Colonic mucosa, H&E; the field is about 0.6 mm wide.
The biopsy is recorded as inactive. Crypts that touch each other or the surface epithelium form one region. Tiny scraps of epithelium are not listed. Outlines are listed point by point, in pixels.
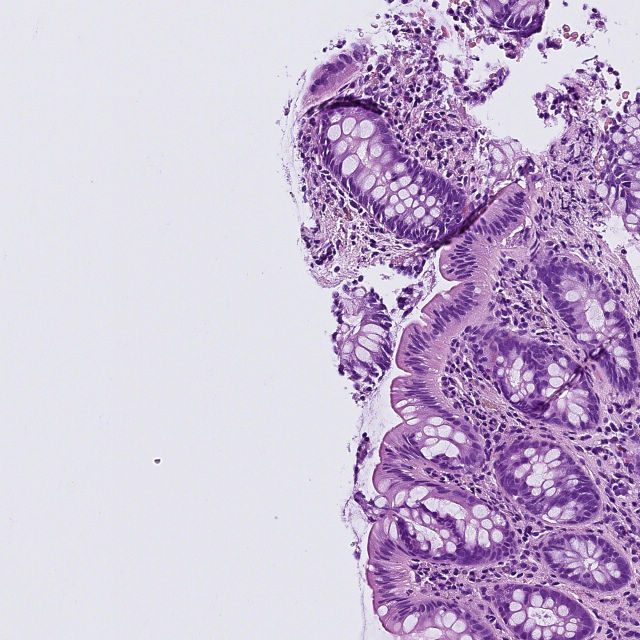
Epithelium:
368,49 358,43 333,55 313,73 306,97 317,100 346,82 366,62
340,97 320,115 316,145 323,164 395,236 438,252 441,275 456,282 425,304 397,346 392,318 374,288 349,280 331,294 337,325 329,337 337,373 353,383 353,397 371,399 393,364 404,372 390,387 390,404 401,421 379,447 372,476 375,496 366,509 371,524 366,580 373,610 394,639 497,639 471,610 415,594 407,561 479,567 518,551 516,534 495,504 426,479 418,468 456,472 480,460 479,437 440,396 438,375 450,339 483,311 492,251 525,223 543,172 514,140 488,142 484,155 490,174 507,184 489,210 478,215 458,188 402,150 374,103
479,0 489,26 518,43 541,30 550,6 549,0
639,96 604,121 594,135 597,154 587,165 590,189 629,231 639,228
432,254 417,249 412,253 395,257 391,261 390,267 399,275 416,279 423,272 427,261 432,258
413,283 403,287 395,299 396,306 402,312 404,318 410,315 424,299 423,293 419,291
489,334 482,361 506,401 545,425 578,434 597,427 602,409 592,377 570,355 504,330
541,268 539,277 549,303 593,364 598,384 615,396 637,391 639,356 619,298 605,278 586,264 565,258
497,457 494,467 499,484 536,517 567,527 590,523 599,514 602,502 598,490 562,444 543,439 516,441
494,592 496,609 519,639 585,639 595,628 589,612 556,589 509,583
544,543 542,553 547,565 573,585 609,595 624,588 631,579 628,560 602,536 582,531 559,532
Epithelium makes up about 50% of the tissue, in 11 regions, 5 cut by the border.